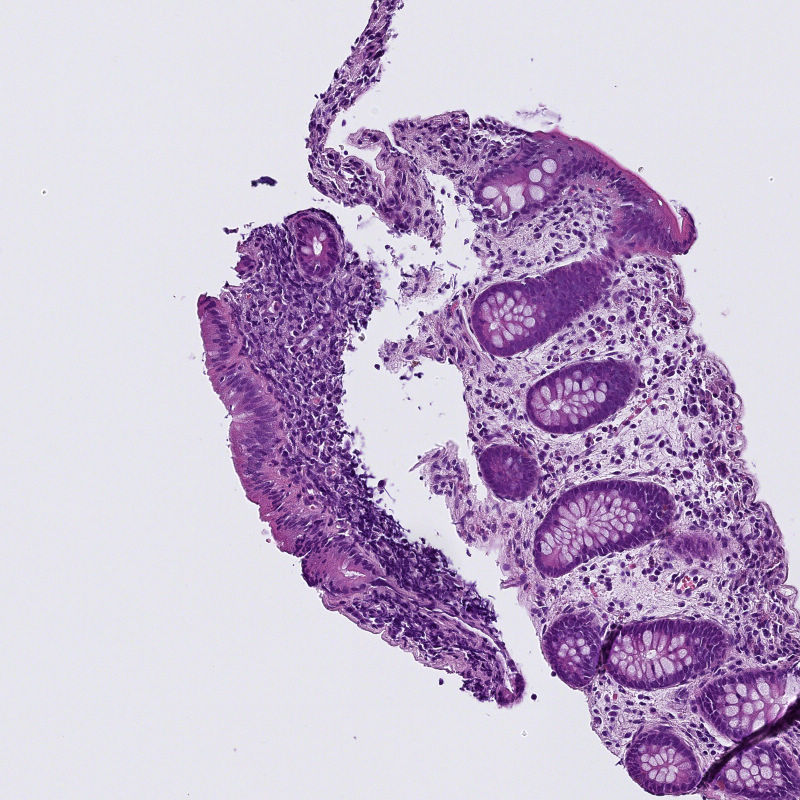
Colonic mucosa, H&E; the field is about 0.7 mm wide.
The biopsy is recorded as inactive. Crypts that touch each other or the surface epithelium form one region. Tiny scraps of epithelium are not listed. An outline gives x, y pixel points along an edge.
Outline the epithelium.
300,217 294,225 295,255 306,274 324,278 336,268 341,256 337,236 325,221 314,216
691,215 682,207 679,226 656,191 593,145 557,130 529,133 513,157 478,180 473,196 485,216 508,228 550,208 569,186 578,185 612,198 612,222 601,251 539,277 497,283 481,294 470,316 477,340 502,357 544,343 598,304 625,259 685,254 697,239
202,294 197,313 206,370 231,417 232,459 246,496 258,506 279,547 301,560 310,585 335,598 376,586 380,573 373,562 319,514 301,506 277,473 280,422 275,405 240,357 227,307
636,368 611,358 565,366 530,387 526,412 546,433 581,433 626,405 638,382
489,448 479,460 481,474 487,486 496,494 512,500 528,497 538,481 538,468 534,459 512,445 502,444
672,496 652,482 610,479 578,485 556,501 536,530 534,564 557,578 594,559 639,548 671,526
542,648 554,672 572,687 588,685 604,670 627,688 651,692 718,667 732,645 710,620 669,618 619,625 603,639 597,617 583,611 558,619
665,542 666,549 673,556 687,563 718,558 729,548 725,537 702,533 669,535
640,733 634,739 625,759 627,771 632,779 649,793 658,796 679,796 693,790 701,774 698,759 692,749 681,738 662,727
791,661 780,667 726,675 707,685 694,701 695,709 717,732 740,742 710,770 716,785 731,796 799,799 799,767 775,744 758,743 799,719 799,694 791,703 784,701 787,677 799,679 799,669
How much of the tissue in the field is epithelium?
About 30%.